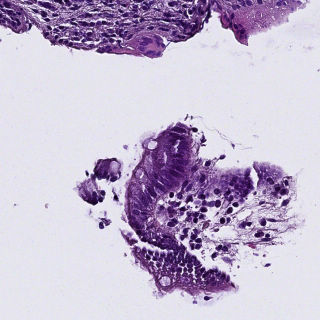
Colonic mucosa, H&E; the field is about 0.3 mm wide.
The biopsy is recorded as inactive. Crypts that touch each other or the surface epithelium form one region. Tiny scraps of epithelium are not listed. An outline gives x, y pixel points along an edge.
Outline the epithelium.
(166, 46) (161, 37) (148, 33) (137, 34) (127, 40) (110, 39) (97, 51) (100, 54) (156, 59) (162, 56)
(178, 125) (146, 141) (126, 185) (127, 221) (142, 242) (153, 246) (152, 249) (135, 246) (131, 252) (135, 262) (152, 276) (161, 291) (183, 291) (190, 295) (221, 292) (234, 286) (230, 277) (216, 268) (203, 267) (156, 219) (158, 203) (188, 176) (193, 162) (193, 139) (184, 126)
(221, 12) (219, 14) (219, 19) (222, 27) (230, 30) (238, 42) (246, 45) (249, 41) (249, 34) (251, 31) (241, 25) (233, 14)
(117, 158) (98, 159) (94, 163) (90, 176) (76, 187) (77, 194) (85, 203) (95, 206) (104, 201) (106, 192) (99, 186) (99, 181) (104, 180) (114, 183) (122, 177) (123, 163)
(292, 178) (276, 166) (255, 162) (244, 169) (215, 168) (205, 181) (204, 189) (238, 204) (257, 190) (277, 200) (289, 194)
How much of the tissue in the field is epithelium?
About 35%.